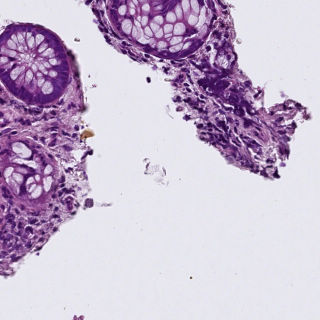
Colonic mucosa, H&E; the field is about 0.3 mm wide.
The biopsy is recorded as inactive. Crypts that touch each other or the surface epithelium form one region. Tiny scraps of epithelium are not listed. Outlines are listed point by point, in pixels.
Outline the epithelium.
9,25 0,36 1,81 27,104 42,107 58,100 72,77 72,62 64,43 41,25
109,0 108,15 121,38 161,59 188,57 202,71 197,84 241,119 256,115 246,92 230,78 237,55 213,31 219,17 213,0
12,137 0,151 1,190 4,195 32,208 43,206 60,185 57,163 32,140
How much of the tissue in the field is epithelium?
About 40%.